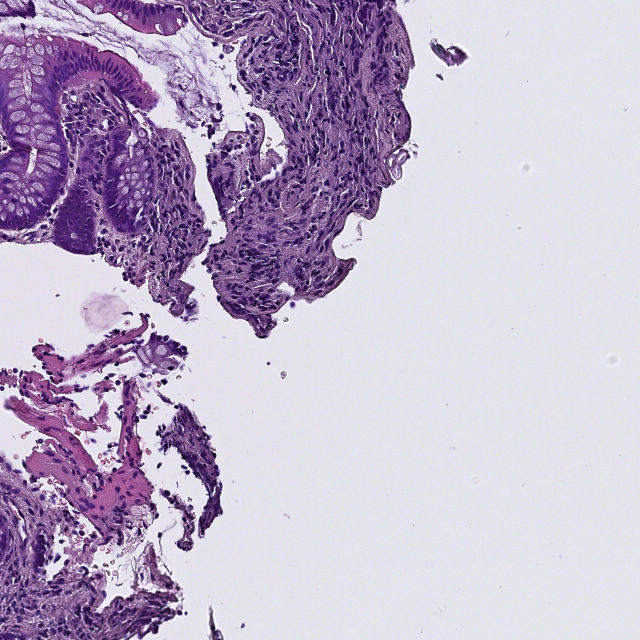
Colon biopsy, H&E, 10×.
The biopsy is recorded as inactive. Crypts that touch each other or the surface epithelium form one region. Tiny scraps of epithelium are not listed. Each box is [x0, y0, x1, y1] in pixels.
Epithelium makes up about 15% of the tissue, in 6 regions, 3 cut by the border.
Epithelium:
[0, 33, 158, 231]
[0, 0, 37, 20]
[75, 0, 188, 37]
[102, 121, 157, 235]
[53, 138, 103, 255]
[132, 333, 188, 376]